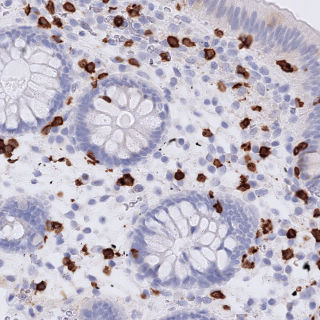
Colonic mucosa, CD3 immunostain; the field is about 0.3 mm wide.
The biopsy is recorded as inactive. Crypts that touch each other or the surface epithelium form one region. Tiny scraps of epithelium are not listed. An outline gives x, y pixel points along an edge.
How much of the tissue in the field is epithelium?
About 35%.
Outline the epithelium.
39,28 0,28 0,60 4,56 10,57 11,51 15,49 23,58 30,50 35,54 47,50 51,58 59,61 59,65 53,69 55,84 51,89 53,93 46,102 47,113 38,116 30,104 24,104 19,97 12,102 6,101 2,108 5,118 0,121 0,133 4,135 24,135 39,131 54,120 72,91 74,69 66,48 59,40
128,75 103,77 79,97 75,135 80,150 93,163 109,168 131,167 144,161 163,141 170,126 170,109 156,87; excluding 92,140 92,137 100,127 93,119 101,113 95,105 96,99 100,99 108,105 113,105 120,111 127,111 134,115 138,112 141,104 145,100 151,102 152,108 149,116 157,118 159,123 144,131 141,135 142,140 136,149 131,149 128,146 128,139 132,129 124,125 115,125 111,133 101,144 95,143
156,0 199,14 245,44 275,55 281,68 300,77 305,113 301,140 295,148 294,171 305,188 319,197 319,31 271,1
12,197 0,206 0,250 26,255 43,246 57,228 57,223 49,207 39,199
258,212 238,198 212,191 171,195 139,217 130,233 129,258 138,275 156,288 204,291 236,275 253,247
79,314 79,319 127,319 121,307 108,298 88,300